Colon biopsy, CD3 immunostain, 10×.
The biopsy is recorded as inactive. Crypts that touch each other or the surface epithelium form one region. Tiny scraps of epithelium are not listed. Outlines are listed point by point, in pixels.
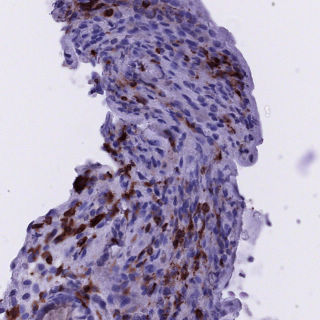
Epithelium:
(35, 318) (95, 319) (87, 301) (78, 293) (61, 293) (40, 309)
Epithelium makes up under 5% of the tissue, in 1 region, 1 cut by the border.